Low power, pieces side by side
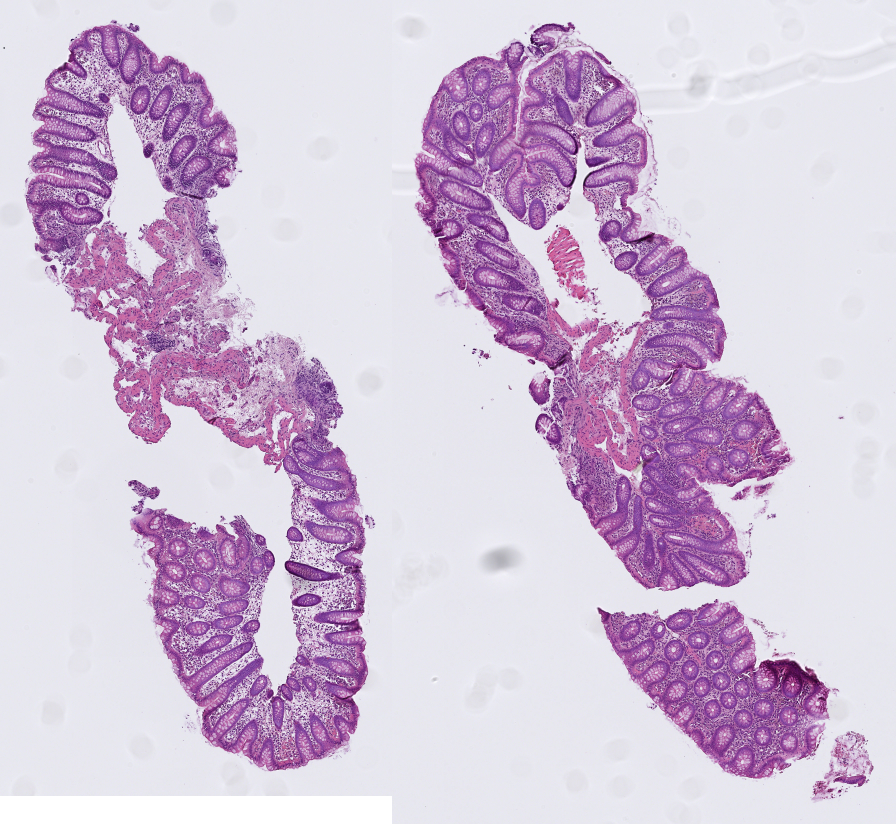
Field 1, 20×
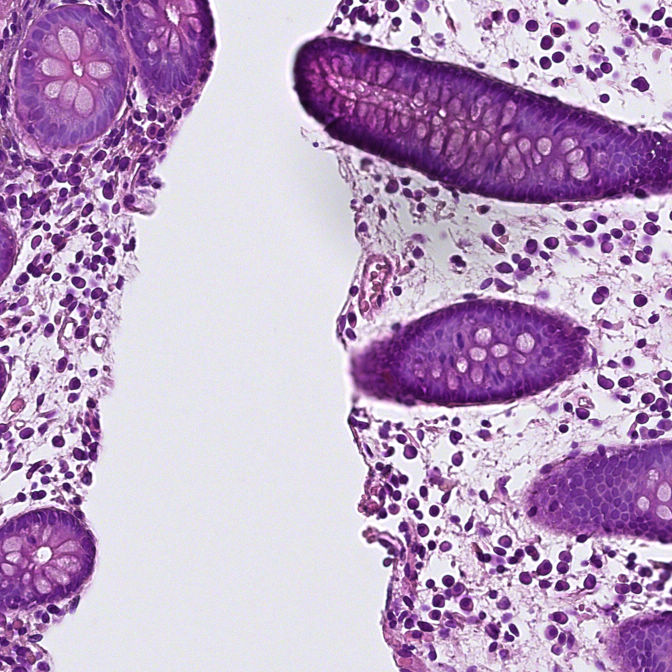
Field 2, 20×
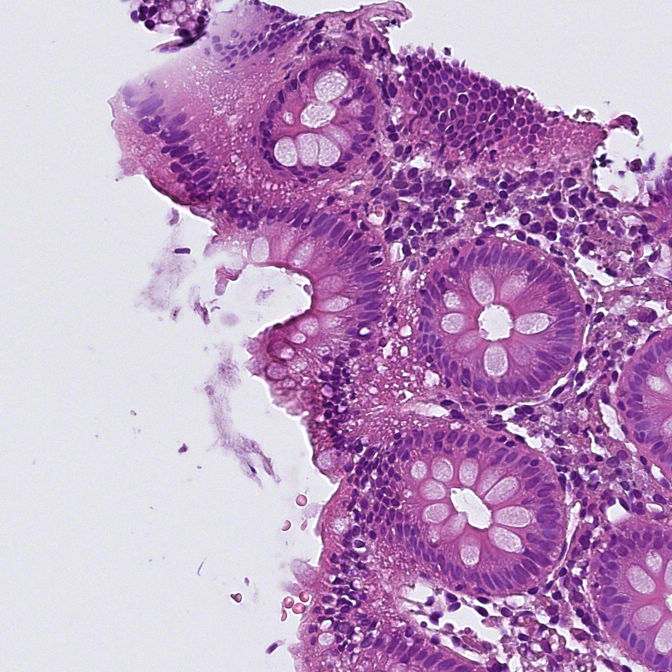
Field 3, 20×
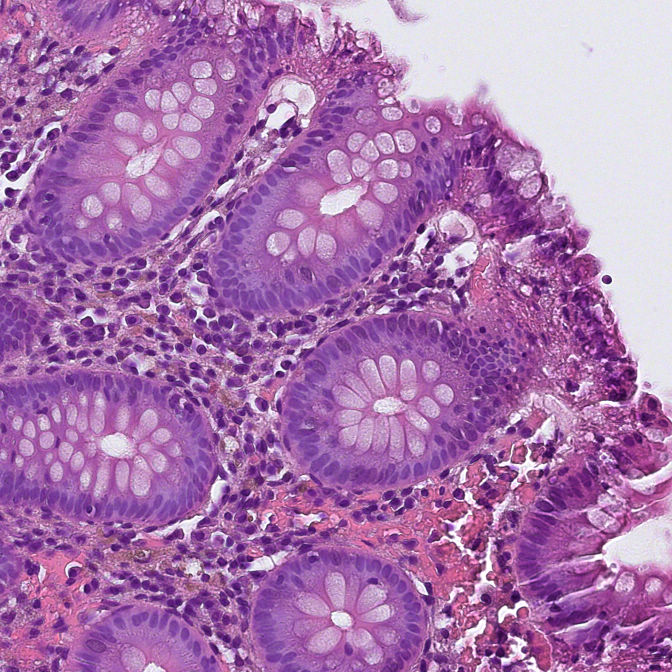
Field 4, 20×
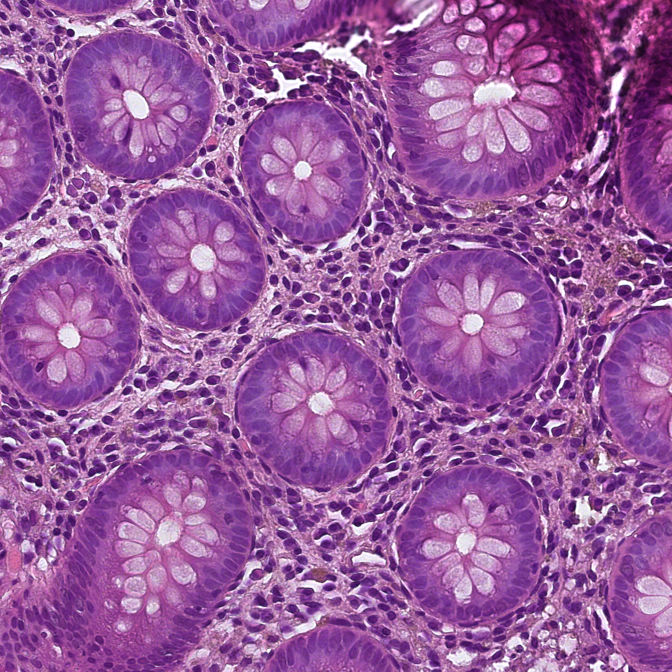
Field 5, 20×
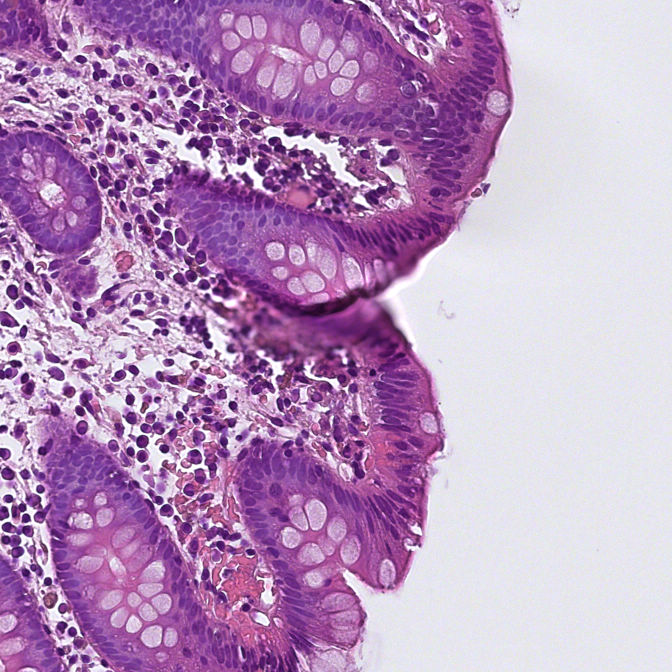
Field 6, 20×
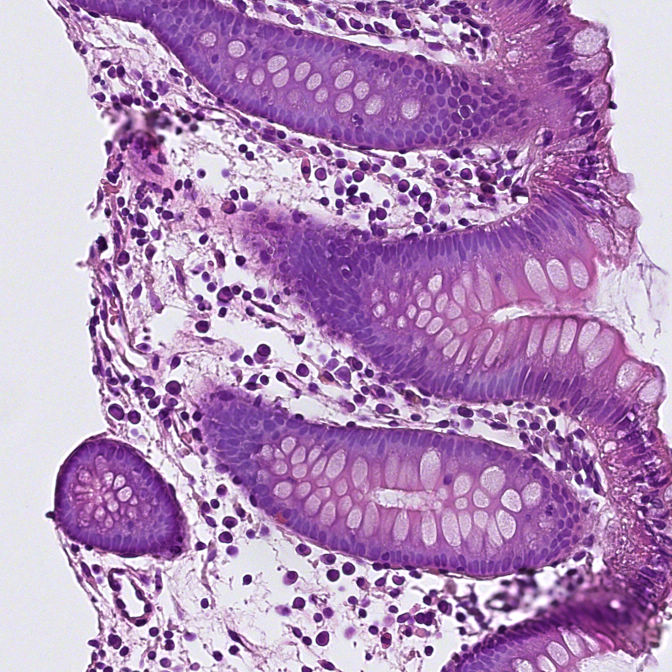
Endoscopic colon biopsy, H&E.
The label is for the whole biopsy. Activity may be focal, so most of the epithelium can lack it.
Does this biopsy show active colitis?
Inactive: the epithelium is free of neutrophils.